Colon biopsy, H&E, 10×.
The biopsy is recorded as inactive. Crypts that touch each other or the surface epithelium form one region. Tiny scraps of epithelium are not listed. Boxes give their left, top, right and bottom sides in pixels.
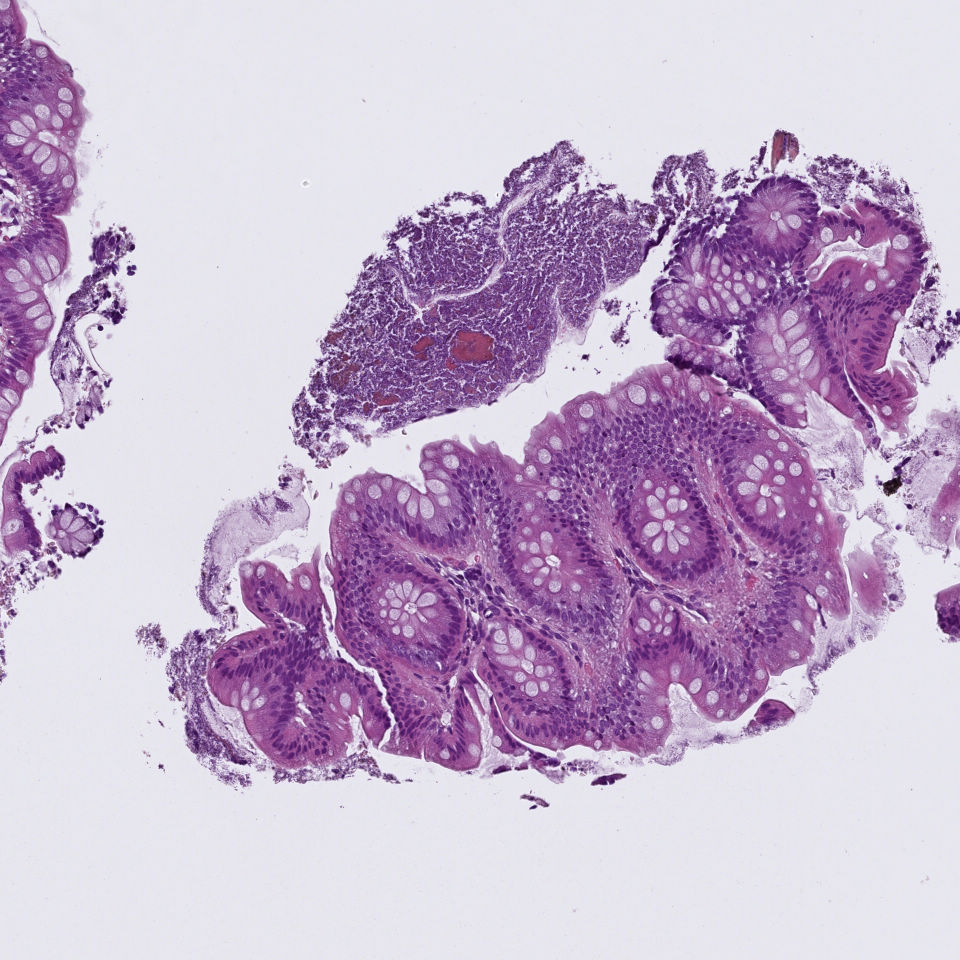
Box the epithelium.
left=0, top=0, right=86, bottom=449
left=205, top=174, right=929, bottom=775
left=0, top=446, right=66, bottom=558
left=46, top=505, right=103, bottom=558
left=935, top=584, right=959, bottom=637
left=757, top=699, right=791, bottom=726
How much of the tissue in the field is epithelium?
About 55%.